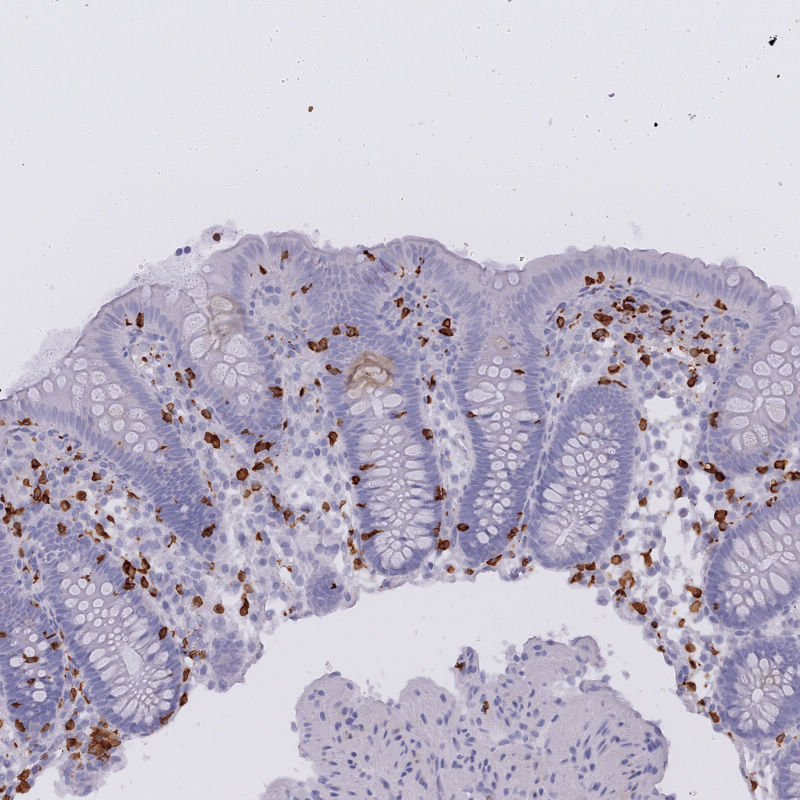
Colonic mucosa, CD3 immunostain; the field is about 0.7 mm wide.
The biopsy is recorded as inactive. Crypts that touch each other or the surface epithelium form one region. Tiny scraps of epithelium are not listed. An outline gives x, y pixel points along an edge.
Epithelium:
0,399 0,440 12,428 42,424 72,435 140,491 183,544 220,557 229,542 224,508 173,414 129,360 125,338 153,329 226,432 256,458 290,452 282,364 249,297 257,277 279,276 302,302 359,551 379,575 408,577 438,548 445,519 418,347 381,310 401,282 415,280 459,328 450,381 471,456 454,527 459,549 484,564 510,546 526,517 537,564 565,572 598,561 621,530 641,430 632,391 603,378 569,396 545,444 545,311 584,282 610,278 741,312 750,330 726,366 697,445 734,478 773,463 799,434 799,313 785,291 746,266 654,248 571,247 500,268 420,235 338,248 297,230 243,236 186,274 145,278 120,293 53,369
799,483 759,505 708,552 703,594 729,630 762,627 799,600
0,513 0,680 16,728 45,734 57,719 66,650 104,724 133,737 167,727 189,673 144,590 97,540 52,513 36,534 50,615 24,591
234,623 223,628 212,642 211,666 222,687 234,685 242,675 246,661 246,643
322,558 307,583 306,597 312,610 328,615 344,604 347,588 338,570
791,634 753,639 720,667 715,679 720,719 744,742 760,747 799,718 799,640
799,738 785,749 775,765 772,780 774,799 799,799
Epithelium makes up about 50% of the tissue, in 7 regions, 5 cut by the border.